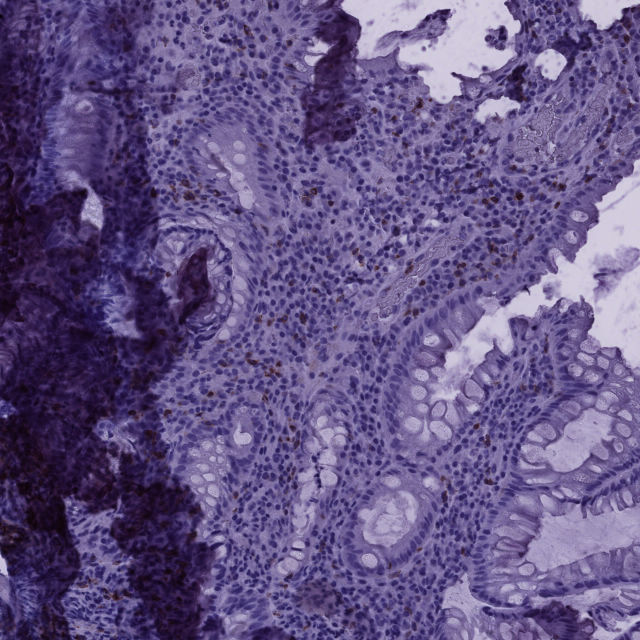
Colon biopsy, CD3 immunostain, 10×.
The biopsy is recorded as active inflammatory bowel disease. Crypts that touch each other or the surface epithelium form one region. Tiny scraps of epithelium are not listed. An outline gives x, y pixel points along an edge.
Epithelium:
91,0 76,1 60,19 30,180 35,204 58,202 74,215 104,189 119,75 105,9
240,105 214,112 187,133 182,156 200,204 153,233 143,263 190,332 187,357 201,365 249,327 267,241 282,215 270,142
282,0 284,19 300,35 285,60 285,76 304,105 332,102 370,81 409,72 400,46 361,52 363,25 345,9 346,0
639,138 562,204 515,266 447,299 395,348 381,400 393,465 360,493 339,534 344,559 364,578 390,574 422,549 453,498 443,462 524,350 549,342 557,394 519,436 483,518 467,579 478,604 451,588 434,639 594,639 599,628 639,612 639,371 617,348 593,342 592,306 564,299 537,317 513,316 480,361 449,362 483,318 558,273 559,259 575,261 600,221 599,205 637,176; excluding 620,591 618,595 613,595 608,601 590,606 584,612 563,602 563,599 566,597 581,595 594,590 617,589; excluding 638,528 627,544 568,562 550,560 540,547 544,533 552,527 630,527 634,521
250,397 238,398 224,412 189,431 178,448 173,479 190,491 199,505 196,538 215,548 202,586 198,639 275,639 268,603 247,591 221,599 231,553 228,515 238,488 259,455 265,431 262,405
337,386 319,389 302,418 287,493 287,532 272,570 276,580 286,583 298,581 305,574 319,531 334,514 345,486 355,434 352,400
Epithelium makes up about 35% of the tissue, in 6 regions, 4 cut by the border.